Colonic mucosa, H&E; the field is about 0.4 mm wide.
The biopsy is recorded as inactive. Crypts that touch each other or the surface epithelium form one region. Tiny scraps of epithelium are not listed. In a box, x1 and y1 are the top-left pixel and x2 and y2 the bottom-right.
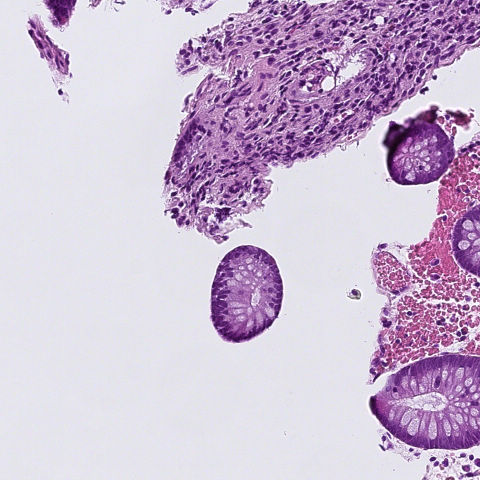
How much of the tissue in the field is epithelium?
About 20%.
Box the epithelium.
x1=386 y1=121 x2=455 y2=186
x1=211 y1=246 x2=284 y2=343
x1=452 y1=205 x2=479 y2=277
x1=370 y1=353 x2=479 y2=451